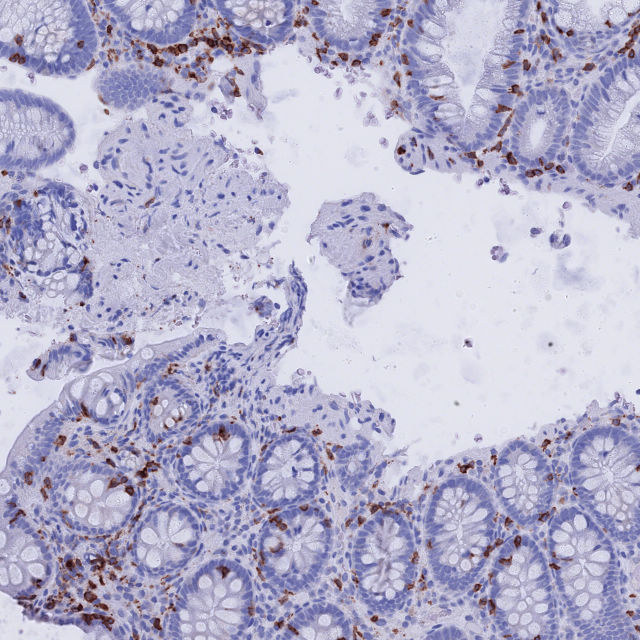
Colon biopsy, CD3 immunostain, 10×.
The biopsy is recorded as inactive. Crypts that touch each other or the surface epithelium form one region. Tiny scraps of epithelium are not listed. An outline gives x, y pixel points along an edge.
Epithelium makes up about 50% of the tissue, in 25 regions, 15 cut by the border.
Epithelium:
(0, 89) (0, 169) (37, 171) (55, 165) (73, 151) (77, 128) (61, 107) (21, 89)
(0, 0) (0, 58) (54, 77) (92, 68) (98, 36) (82, 0)
(96, 82) (99, 99) (108, 107) (120, 111) (135, 111) (172, 91) (168, 75) (149, 67) (105, 72)
(102, 0) (128, 32) (159, 45) (182, 41) (197, 19) (196, 0)
(213, 0) (225, 22) (249, 41) (275, 47) (289, 38) (295, 26) (295, 0)
(302, 0) (319, 39) (342, 52) (374, 46) (386, 29) (393, 0) (350, 0) (344, 6) (345, 19) (340, 7) (345, 0)
(422, 0) (403, 33) (400, 63) (406, 92) (459, 149) (478, 151) (498, 133) (519, 91) (533, 0) (492, 0) (504, 5) (502, 28) (483, 61) (467, 108) (455, 73) (443, 57) (452, 33) (449, 16) (469, 0)
(561, 86) (532, 90) (518, 104) (509, 125) (508, 153) (530, 169) (550, 166) (564, 148) (571, 97)
(546, 0) (547, 22) (563, 49) (571, 55) (595, 52) (621, 35) (639, 17) (639, 0) (615, 0) (602, 8) (598, 15) (588, 14) (585, 0)
(639, 48) (612, 64) (589, 87) (575, 121) (572, 161) (580, 173) (601, 186) (611, 186) (639, 171) (639, 101) (613, 149) (608, 149) (608, 130) (639, 92)
(48, 180) (14, 202) (10, 248) (38, 297) (82, 306) (96, 292) (82, 245) (85, 211) (73, 185)
(221, 330) (200, 326) (136, 351) (124, 335) (80, 330) (34, 359) (33, 381) (67, 381) (16, 438) (0, 472) (0, 592) (24, 604) (54, 576) (52, 548) (27, 510) (35, 496) (65, 527) (106, 539) (130, 526) (141, 499) (135, 483) (114, 466) (62, 457) (68, 432) (84, 422) (119, 424) (138, 392) (148, 441) (189, 431) (202, 406) (177, 372) (220, 343)
(183, 506) (161, 505) (138, 524) (129, 545) (136, 570) (152, 578) (163, 578) (182, 571) (197, 554) (201, 527)
(234, 419) (223, 419) (192, 435) (177, 456) (175, 470) (180, 482) (210, 503) (234, 497) (250, 469) (252, 439)
(287, 433) (268, 447) (252, 485) (262, 506) (285, 510) (263, 528) (258, 559) (260, 569) (273, 585) (288, 592) (303, 592) (326, 569) (334, 547) (334, 527) (322, 508) (309, 504) (320, 489) (322, 457) (309, 439)
(363, 434) (358, 435) (337, 451) (335, 467) (338, 477) (345, 486) (351, 489) (358, 489) (364, 485) (375, 463) (375, 447) (372, 441)
(387, 509) (371, 518) (357, 533) (353, 544) (352, 577) (362, 603) (375, 613) (392, 615) (403, 608) (411, 595) (418, 554) (410, 525) (401, 514)
(466, 476) (436, 487) (424, 517) (429, 566) (439, 584) (451, 592) (463, 592) (475, 582) (494, 546) (497, 512) (492, 496) (480, 482)
(513, 439) (494, 466) (496, 493) (512, 520) (521, 526) (539, 526) (553, 506) (556, 475) (537, 446)
(599, 426) (577, 440) (570, 479) (586, 509) (567, 506) (556, 513) (548, 556) (565, 614) (582, 639) (639, 639) (613, 545) (639, 537) (639, 437)
(53, 620) (53, 624) (58, 627) (78, 628) (85, 639) (128, 639) (121, 625) (100, 612) (87, 612) (77, 616) (62, 615)
(249, 573) (231, 559) (215, 559) (202, 566) (177, 594) (169, 619) (170, 639) (241, 639) (255, 612)
(355, 634) (339, 606) (320, 602) (299, 611) (279, 639) (355, 639)
(425, 639) (469, 639) (466, 633) (456, 626) (446, 626) (431, 631)
(510, 538) (499, 548) (489, 579) (488, 603) (500, 637) (557, 639) (558, 608) (544, 553) (531, 538)